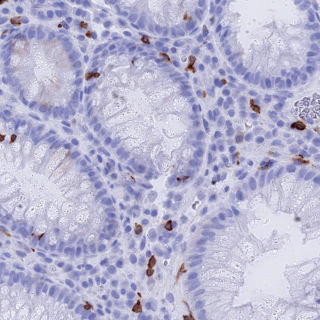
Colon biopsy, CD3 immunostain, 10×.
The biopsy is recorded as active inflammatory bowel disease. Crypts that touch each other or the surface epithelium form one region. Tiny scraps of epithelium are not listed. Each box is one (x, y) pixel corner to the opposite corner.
Epithelium:
(0, 105) to (119, 260)
(0, 24) to (207, 189)
(98, 0) to (319, 93)
(178, 159) to (319, 319)
(0, 257) to (104, 319)
Epithelium makes up about 60% of the tissue, in 5 regions, 5 cut by the border.